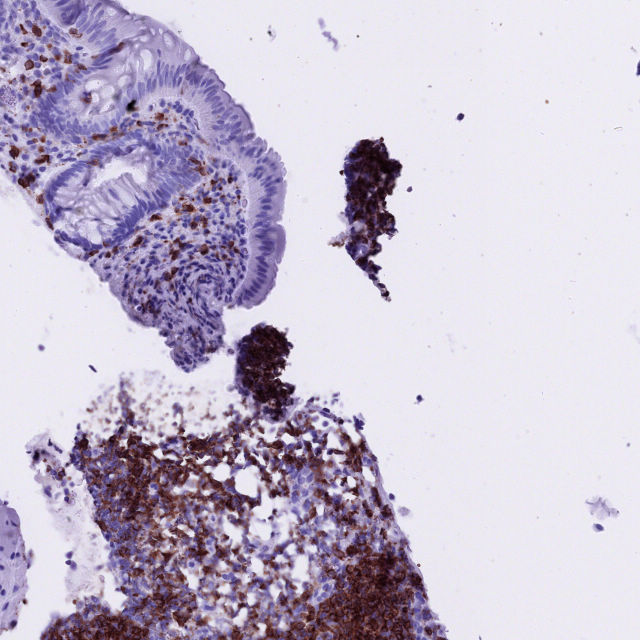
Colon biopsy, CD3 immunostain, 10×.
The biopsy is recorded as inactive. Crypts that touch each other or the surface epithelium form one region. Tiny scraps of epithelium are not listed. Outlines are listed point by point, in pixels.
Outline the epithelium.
39,0 88,52 38,101 41,126 56,139 88,138 117,130 152,98 186,100 198,112 207,151 230,156 244,171 251,255 234,303 245,309 260,304 275,284 286,248 280,222 287,182 281,158 256,134 248,112 163,24 114,0
199,157 188,144 141,130 124,135 50,180 43,192 45,223 84,251 114,248 200,181; excluding 93,185 93,181 97,179 98,176 106,168 106,165 110,164 114,160 119,160 125,166 140,170 145,177 143,182 138,182 131,172 125,171 116,177 112,177 102,181 97,186
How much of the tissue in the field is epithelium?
About 20%.